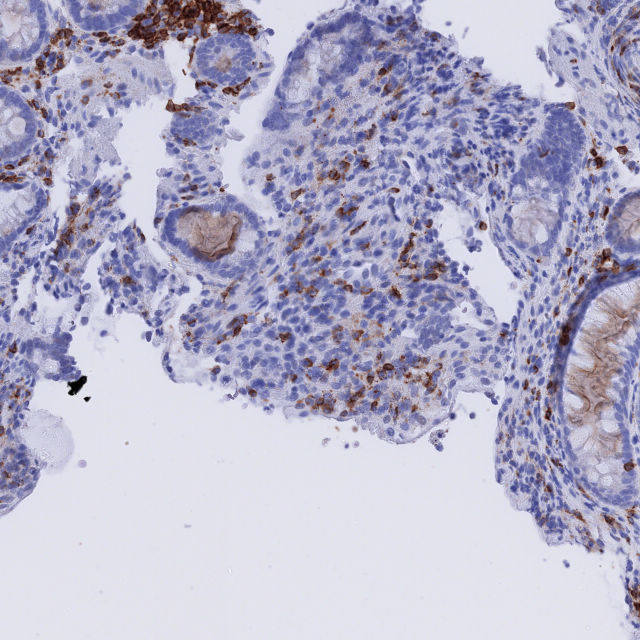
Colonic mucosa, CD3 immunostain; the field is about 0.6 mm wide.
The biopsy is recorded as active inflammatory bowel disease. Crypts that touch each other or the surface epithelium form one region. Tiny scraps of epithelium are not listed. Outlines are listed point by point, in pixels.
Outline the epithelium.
1,86 0,162 21,155 37,137 37,120 28,102 17,92
0,0 0,65 26,62 41,52 48,38 47,5 44,0
66,0 70,15 86,30 107,30 122,25 133,18 147,1
175,111 171,132 174,138 184,145 209,144 220,132 214,115 205,109 187,105
224,28 198,46 195,67 202,77 218,86 236,87 244,84 254,71 258,52 244,32
367,18 358,11 347,12 317,26 296,46 265,120 270,130 284,130 321,97 327,86 359,73 376,39
557,101 542,108 546,121 509,183 504,215 508,238 534,259 549,258 558,243 587,143 581,121
33,181 0,177 0,260 47,207 44,190
168,215 163,238 214,277 243,281 257,269 265,253 266,232 260,218 235,197 178,208
639,189 615,205 605,229 608,242 623,254 639,254
71,334 67,331 49,333 26,341 21,346 21,362 26,371 52,382 77,379 81,371 76,359 69,353
639,269 613,269 587,287 562,329 549,383 570,467 584,488 615,507 638,497 627,410 639,358
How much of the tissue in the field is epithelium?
About 20%.